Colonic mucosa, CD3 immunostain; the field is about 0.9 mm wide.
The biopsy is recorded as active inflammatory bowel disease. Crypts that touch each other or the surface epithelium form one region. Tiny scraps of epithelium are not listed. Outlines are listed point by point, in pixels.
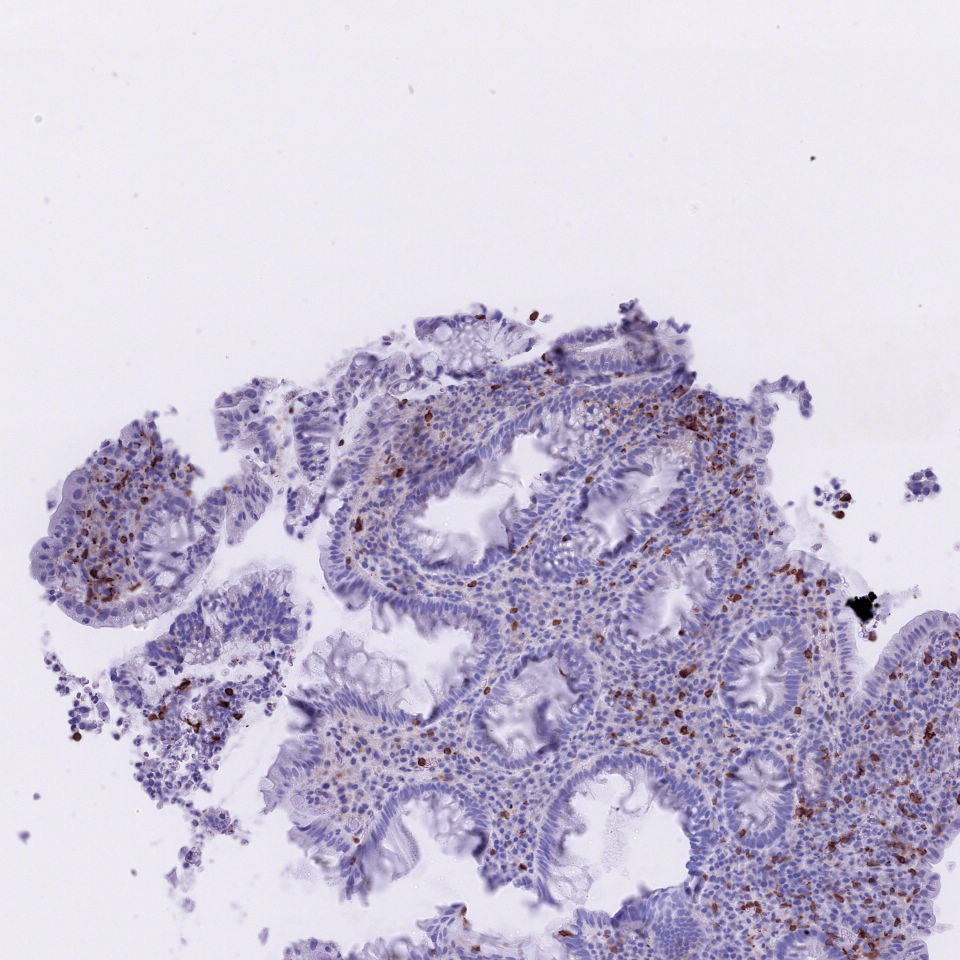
Epithelium makes up about 45% of the tissue, in 17 regions, 4 cut by the border.
Epithelium:
(272, 380) (256, 378) (215, 402) (214, 427) (222, 447) (238, 446) (252, 453) (241, 463) (241, 471) (201, 501) (163, 489) (141, 518) (135, 556) (145, 592) (123, 602) (66, 594) (59, 604) (69, 617) (90, 627) (146, 625) (188, 597) (210, 565) (222, 530) (231, 546) (242, 542) (272, 503) (275, 490) (269, 479) (282, 465) (272, 430) (275, 419) (265, 409)
(498, 310) (483, 307) (471, 313) (418, 319) (414, 323) (415, 335) (431, 345) (431, 350) (396, 352) (386, 357) (359, 352) (332, 392) (310, 393) (293, 418) (297, 468) (308, 482) (287, 491) (283, 529) (288, 537) (301, 542) (321, 517) (328, 520) (330, 529) (318, 546) (318, 560) (331, 592) (349, 611) (358, 612) (368, 606) (373, 622) (380, 623) (385, 633) (390, 631) (392, 615) (398, 623) (408, 617) (425, 639) (435, 639) (447, 629) (462, 629) (470, 639) (468, 647) (452, 653) (439, 688) (428, 688) (432, 703) (425, 717) (400, 706) (406, 701) (404, 692) (412, 686) (406, 663) (368, 652) (363, 643) (345, 632) (329, 636) (325, 645) (314, 650) (301, 665) (303, 674) (316, 681) (305, 687) (300, 684) (287, 696) (298, 717) (287, 724) (292, 736) (279, 746) (259, 790) (266, 811) (281, 807) (288, 811) (292, 824) (289, 840) (310, 856) (325, 880) (339, 889) (342, 900) (355, 895) (365, 900) (377, 878) (395, 881) (418, 863) (419, 845) (402, 818) (413, 812) (406, 807) (410, 802) (416, 808) (424, 806) (430, 831) (436, 839) (449, 843) (455, 854) (467, 854) (480, 862) (489, 844) (489, 814) (484, 804) (472, 793) (442, 781) (407, 784) (393, 794) (357, 844) (330, 819) (310, 818) (301, 790) (319, 773) (333, 750) (325, 735) (329, 724) (361, 720) (390, 727) (429, 725) (453, 710) (483, 681) (503, 649) (498, 619) (466, 603) (389, 591) (364, 574) (349, 552) (352, 515) (383, 441) (405, 413) (406, 396) (442, 377) (478, 378) (505, 359) (533, 347) (527, 327); excluding (360, 389) (370, 398) (369, 406) (364, 413) (359, 427) (353, 434) (350, 443) (343, 450) (334, 468) (331, 469) (330, 450) (332, 442) (342, 426) (345, 413) (349, 407) (353, 394)
(690, 324) (671, 316) (650, 319) (631, 300) (619, 305) (619, 323) (558, 338) (546, 364) (561, 373) (610, 374) (622, 381) (546, 395) (450, 467) (426, 477) (392, 518) (398, 545) (425, 570) (462, 577) (482, 574) (513, 555) (609, 448) (693, 383); excluding (553, 461) (552, 467) (539, 476) (537, 481) (540, 485) (534, 484) (531, 487) (526, 506) (521, 507) (512, 495) (499, 510) (483, 520) (481, 525) (485, 545) (478, 560) (479, 547) (470, 536) (462, 533) (453, 539) (447, 533) (439, 538) (434, 530) (416, 521) (425, 516) (432, 499) (444, 500) (457, 490) (478, 494) (500, 483) (506, 474) (502, 465) (512, 455) (515, 439) (519, 436) (534, 434) (535, 448)
(787, 376) (774, 382) (762, 384) (755, 389) (753, 404) (758, 413) (755, 424) (759, 437) (752, 452) (752, 462) (755, 469) (755, 495) (773, 523) (781, 522) (783, 513) (770, 493) (765, 489) (769, 485) (769, 466) (766, 455) (772, 443) (770, 422) (777, 413) (778, 406) (773, 402) (768, 402) (767, 396) (776, 393) (790, 394) (797, 399) (802, 415) (808, 417) (811, 412) (811, 397) (804, 383) (794, 381)
(79, 472) (74, 472) (64, 483) (61, 500) (51, 517) (47, 535) (38, 542) (30, 554) (31, 574) (53, 592) (59, 587) (63, 576) (63, 556) (72, 545) (91, 502) (89, 483) (86, 476)
(702, 437) (677, 428) (630, 449) (544, 539) (537, 575) (566, 583) (592, 573) (685, 510) (705, 473)
(290, 572) (262, 569) (245, 574) (236, 583) (204, 590) (161, 636) (111, 662) (107, 677) (116, 702) (127, 707) (143, 703) (145, 691) (139, 676) (146, 666) (151, 666) (161, 679) (171, 681) (188, 666) (209, 665) (241, 645) (264, 646) (272, 641) (288, 645) (296, 641) (300, 619) (288, 588)
(728, 541) (719, 536) (693, 538) (666, 552) (645, 572) (607, 627) (613, 651) (624, 660) (649, 661) (696, 641) (725, 597) (734, 556); excluding (683, 586) (685, 588) (684, 594) (690, 602) (690, 606) (686, 608) (682, 602) (677, 603) (672, 608) (672, 616) (670, 621) (663, 625) (662, 617) (665, 605) (665, 597) (668, 594) (668, 591) (671, 588) (678, 589) (681, 586)
(794, 616) (750, 624) (730, 648) (719, 689) (738, 722) (774, 724) (797, 707) (810, 677) (811, 646) (806, 628)
(959, 611) (931, 609) (914, 617) (891, 638) (873, 668) (859, 679) (860, 658) (854, 637) (854, 619) (845, 606) (846, 593) (841, 589) (834, 591) (828, 601) (838, 665) (838, 683) (848, 719) (851, 722) (860, 721) (875, 709) (893, 672) (910, 650) (940, 631) (959, 634)
(703, 790) (662, 761) (603, 756) (558, 791) (540, 825) (536, 873) (511, 881) (536, 895) (533, 909) (576, 905) (552, 947) (530, 935) (477, 933) (466, 906) (454, 903) (416, 923) (425, 934) (417, 944) (408, 935) (378, 938) (343, 956) (310, 939) (281, 959) (595, 959) (588, 938) (605, 929) (645, 932) (668, 959) (686, 959) (706, 939) (691, 897) (717, 843); excluding (602, 774) (620, 775) (631, 794) (643, 783) (651, 801) (678, 815) (690, 848) (679, 886) (647, 889) (612, 915) (584, 907) (589, 874) (563, 872) (573, 863) (567, 838) (586, 831) (572, 800) (589, 795)
(585, 648) (571, 640) (546, 643) (502, 674) (474, 714) (474, 749) (507, 770) (562, 751) (598, 696) (598, 675)
(754, 748) (729, 768) (723, 800) (734, 838) (745, 847) (761, 849) (787, 832) (795, 800) (785, 760) (769, 749)
(821, 732) (810, 733) (797, 746) (795, 768) (802, 799) (809, 806) (827, 797) (832, 782) (828, 738)
(200, 818) (200, 824) (214, 833) (225, 832) (231, 823) (230, 817) (225, 811) (215, 808) (209, 809)
(959, 803) (919, 865) (922, 886) (913, 899) (914, 919) (903, 959) (928, 959) (928, 947) (923, 937) (930, 935) (935, 926) (934, 901) (941, 889) (940, 876) (932, 866) (942, 858) (946, 847) (959, 833)
(775, 948) (776, 959) (852, 959) (833, 936) (813, 927) (789, 932)